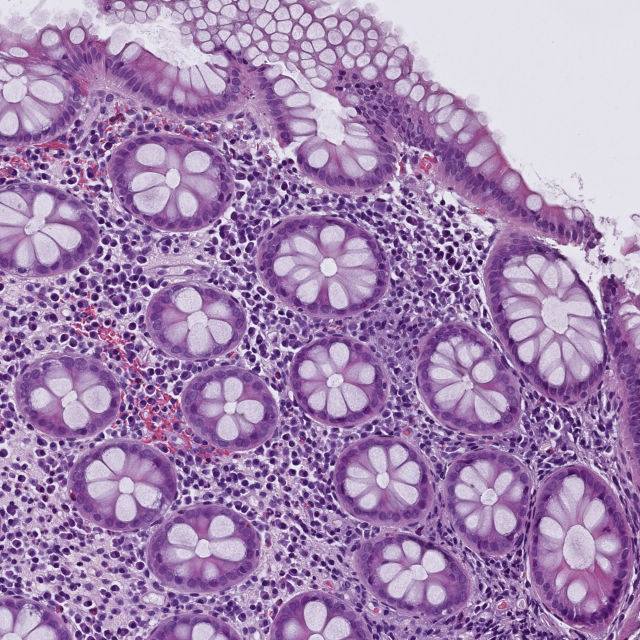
Colonic mucosa, H&E; the field is about 0.6 mm wide.
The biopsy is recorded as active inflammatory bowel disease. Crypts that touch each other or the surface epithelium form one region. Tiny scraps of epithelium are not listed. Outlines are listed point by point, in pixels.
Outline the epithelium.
0,25 0,145 50,139 79,116 96,86 109,85 183,119 215,119 252,97 301,170 334,190 377,190 393,177 401,145 426,152 443,185 508,223 484,279 516,366 570,405 614,370 639,489 639,293 612,276 597,304 569,258 539,239 594,249 603,236 591,214 533,190 476,112 426,80 409,48 391,45 373,18 318,16 310,0 96,0 107,17 178,14 194,45 224,61 206,64 223,83 219,90 205,80 198,86 135,41 114,51 110,38 81,23 28,35; excluding 544,301 546,299 555,299 563,305 568,303 586,303 590,307 590,313 582,315 568,312 565,315 566,328 560,333 551,328 544,320; excluding 277,63 282,62 287,69 293,66 313,88 336,99 346,111 345,117 341,121 345,133 360,133 366,143 363,146 354,146 345,142 336,144 323,138 320,135 319,125 314,116 315,106 310,101 299,104 290,103 292,98 300,96 304,92 293,77 281,71 276,71
0,187 1,269 30,278 64,275 90,255 98,228 75,197 30,182; excluding 46,195 52,201 52,208 50,212 43,218 44,222 36,230 32,230 30,221 34,219 36,216 35,215 36,199 41,195
117,150 110,178 123,206 142,220 172,232 192,232 227,209 234,186 231,173 205,143 162,134 135,138
260,251 259,269 269,289 308,314 353,315 377,302 387,288 389,266 381,247 369,233 343,220 295,217
15,387 21,411 38,428 57,438 80,439 97,433 114,419 121,398 113,375 81,355 41,358
151,301 148,325 154,339 182,358 218,357 240,341 247,327 246,315 233,297 209,286 179,282
196,378 182,404 199,433 227,452 252,448 268,437 278,414 272,394 259,378 242,368 221,368
306,346 290,372 290,384 303,409 334,426 356,424 377,412 387,394 387,379 366,347 343,337 321,338
439,328 428,339 418,365 422,397 434,415 472,433 510,428 520,414 521,399 502,358 484,336 465,324
85,455 70,475 70,497 95,524 119,531 147,526 176,496 173,467 142,443 108,442
219,506 187,509 154,535 149,561 161,581 208,593 231,587 256,568 258,536 242,516
340,459 335,484 345,507 359,518 394,526 420,518 433,495 429,469 422,456 400,439 371,438 355,444
481,450 452,467 445,484 446,508 469,545 500,555 523,538 532,482 517,459
573,466 552,476 538,498 530,574 548,608 569,625 597,634 609,626 628,589 634,554 613,491 591,470
0,598 0,639 73,639 59,618 43,605 23,598
149,638 240,639 236,632 227,624 209,616 194,615 177,616 163,622
270,639 371,639 346,604 322,592 307,592 291,600 281,610
357,551 355,562 361,577 378,598 394,608 435,617 456,611 469,599 470,577 458,560 436,543 397,533 366,542
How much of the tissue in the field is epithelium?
About 55%.